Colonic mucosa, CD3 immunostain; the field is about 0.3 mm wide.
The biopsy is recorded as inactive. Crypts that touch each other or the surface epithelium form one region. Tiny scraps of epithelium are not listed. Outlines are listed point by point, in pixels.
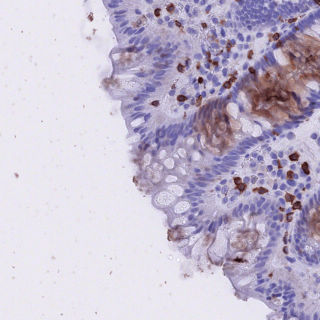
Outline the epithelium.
101,0 116,41 102,85 120,103 134,182 165,216 169,239 188,258 219,266 237,299 252,298 270,310 266,319 319,319 319,302 302,280 275,265 283,203 265,196 228,208 215,202 216,185 251,148 297,128 319,108 319,0 235,0 236,26 246,31 317,10 275,43 233,91 181,117 170,116 162,101 183,58 183,41 148,23 139,12 141,0
319,189 304,205 293,237 298,257 309,266 319,266
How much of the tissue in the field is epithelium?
About 65%.